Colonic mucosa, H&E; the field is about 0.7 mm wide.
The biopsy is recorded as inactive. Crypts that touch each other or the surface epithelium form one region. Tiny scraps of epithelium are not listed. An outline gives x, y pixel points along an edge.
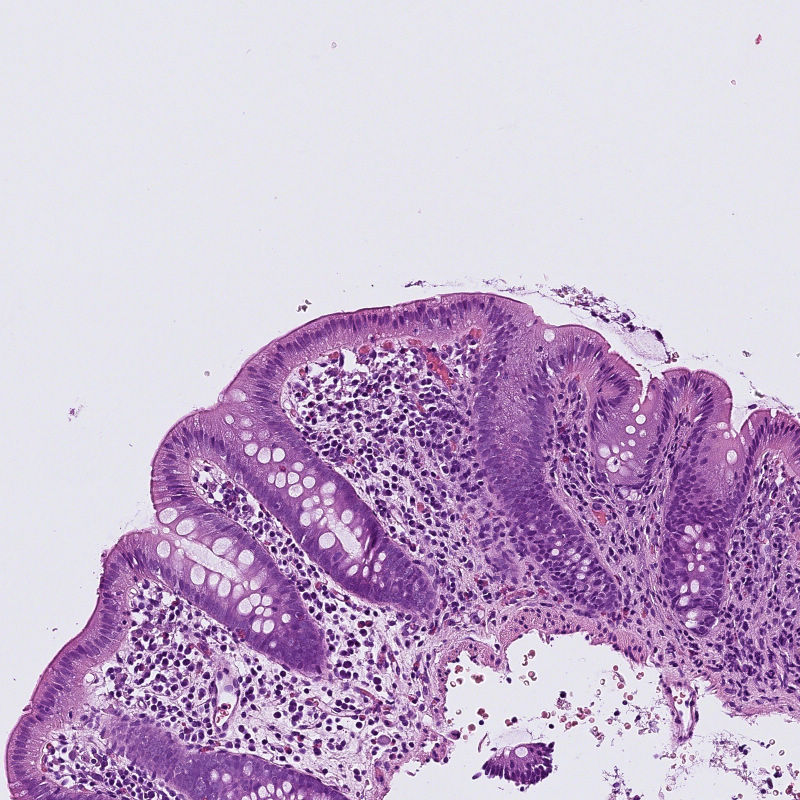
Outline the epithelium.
799,423 761,409 736,430 731,391 718,376 681,367 644,385 599,333 546,323 525,303 493,293 448,293 319,317 261,349 215,406 187,416 161,442 150,488 157,530 122,536 104,559 91,617 49,664 9,737 5,767 12,798 112,799 59,786 40,770 41,751 81,705 86,677 125,641 123,610 140,580 165,583 270,660 307,675 323,670 323,638 293,583 256,540 195,489 196,461 212,462 241,483 313,562 355,596 419,613 435,608 429,579 353,486 301,438 282,407 291,374 333,348 381,338 438,343 466,330 482,336 485,366 474,413 490,489 552,585 593,614 614,610 619,592 547,482 544,441 554,387 572,374 585,381 595,478 622,501 648,484 681,409 690,409 687,450 666,493 660,572 678,620 701,638 711,632 726,597 731,526 757,462 775,452 799,478; excluding 182,540 186,539 192,543 204,546 219,558 227,561 235,568 237,576 235,578 229,578 194,560 188,550 182,547; excluding 330,515 337,522 342,523 343,526 355,536 356,540 360,544 360,552 357,555 353,556 343,546 340,539 330,527
109,730 108,742 116,755 191,799 352,799 311,775 256,755 190,752 163,728 145,721 127,720
552,748 543,743 527,743 504,750 482,766 483,773 489,778 514,783 537,783 552,771
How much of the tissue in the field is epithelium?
About 40%.